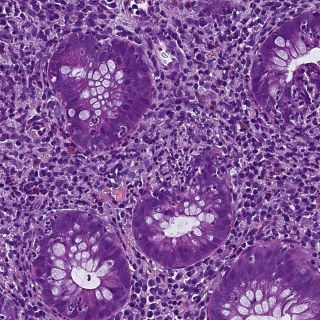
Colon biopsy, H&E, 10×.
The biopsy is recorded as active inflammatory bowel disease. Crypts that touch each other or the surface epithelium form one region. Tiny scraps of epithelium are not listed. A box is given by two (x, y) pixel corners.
Epithelium:
(48, 34)-(154, 152)
(251, 10)-(319, 117)
(32, 210)-(131, 319)
(132, 153)-(233, 269)
(207, 242)-(319, 319)
Epithelium makes up about 40% of the tissue, in 5 regions, 3 cut by the border.